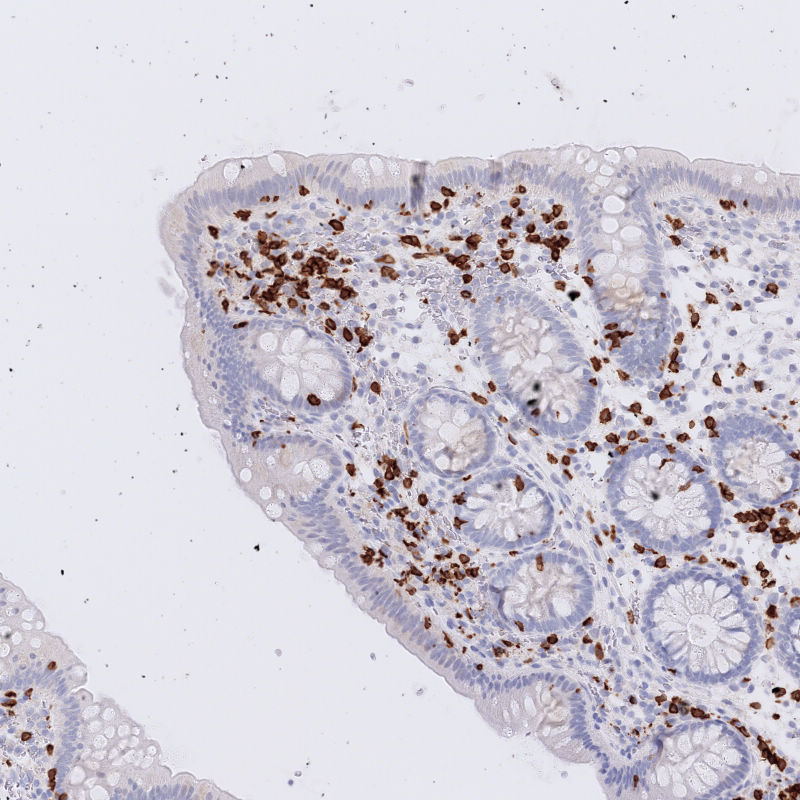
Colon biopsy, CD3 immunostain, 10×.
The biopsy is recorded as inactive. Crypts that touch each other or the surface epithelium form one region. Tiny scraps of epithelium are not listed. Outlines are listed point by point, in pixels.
Epithelium:
202,170 163,207 157,229 187,293 175,296 184,311 182,368 201,422 217,432 238,488 302,542 321,569 332,571 362,612 472,700 499,736 531,736 566,764 593,765 606,799 718,799 740,786 754,756 725,721 660,726 648,751 624,762 594,730 581,682 556,669 509,673 475,661 377,567 335,506 345,463 333,443 302,430 265,434 253,423 254,396 297,416 322,418 343,408 357,387 348,355 302,319 239,316 208,261 211,240 229,217 313,193 353,210 424,212 434,199 461,192 545,194 567,206 576,222 576,266 600,317 602,345 619,371 650,380 673,344 669,273 655,218 660,198 691,193 763,220 797,223 799,173 777,175 765,164 712,158 690,162 658,147 597,152 573,143 434,165 379,154 306,157 276,150 280,171 268,155; excluding 301,330 303,332 301,340 293,350 290,349 288,352 290,355 295,354 297,357 297,361 294,363 285,363 279,358 280,355 285,355 282,350 283,342 290,338 290,335 294,330
491,288 470,314 491,390 541,433 580,434 595,419 601,387 583,346 535,291
433,388 410,408 406,419 409,440 430,471 443,478 459,478 487,463 496,450 497,435 486,412 474,401; excluding 428,406 441,403 452,413 462,410 467,415 467,424 472,428 471,431 453,445 445,443 440,436 432,436 424,422 428,415
549,493 511,468 490,471 470,481 454,499 455,528 482,549 516,550 549,537 555,523
624,452 606,488 618,524 648,552 683,554 708,543 723,516 708,471 689,452 648,440; excluding 625,487 630,481 636,482 645,492 651,504 654,504 665,494 676,496 687,492 693,485 699,485 701,491 697,496 699,501 697,509 708,520 708,524 706,527 700,528 689,522 685,526 687,531 685,534 675,529 666,531 660,535 658,527 656,525 649,525 648,519 645,516 639,519 630,518 628,516 630,512 619,506 622,501 629,501 631,499
718,419 711,427 715,467 726,483 755,506 779,505 793,497 799,488 799,449 791,436 751,414
0,572 0,697 39,691 51,702 57,735 48,772 53,799 91,799 97,785 109,799 239,799 190,772 173,775 161,763 160,745 111,697 95,702 85,689 73,692 87,681 86,666 61,637 45,631 42,612
583,563 554,551 520,555 506,563 488,584 497,613 525,634 574,627 595,603 595,582
658,578 642,604 642,632 655,656 677,677 703,687 746,674 762,636 761,618 743,588 718,571 697,568; excluding 670,586 682,588 685,601 729,601 733,604 732,611 719,618 722,623 721,628 727,636 744,633 748,636 748,640 741,641 735,646 739,660 733,661 728,658 726,660 728,667 725,671 720,670 717,662 708,659 705,649 700,651 700,656 694,661 692,658 694,646 685,638 677,644 673,639 678,634 675,630 663,631 660,628 663,622 656,620 655,614 665,610 665,607 658,602 666,601 670,597 668,591
797,602 785,613 776,633 777,654 784,667 799,684 799,602
Epithelium makes up about 50% of the tissue, in 10 regions, 4 cut by the border.